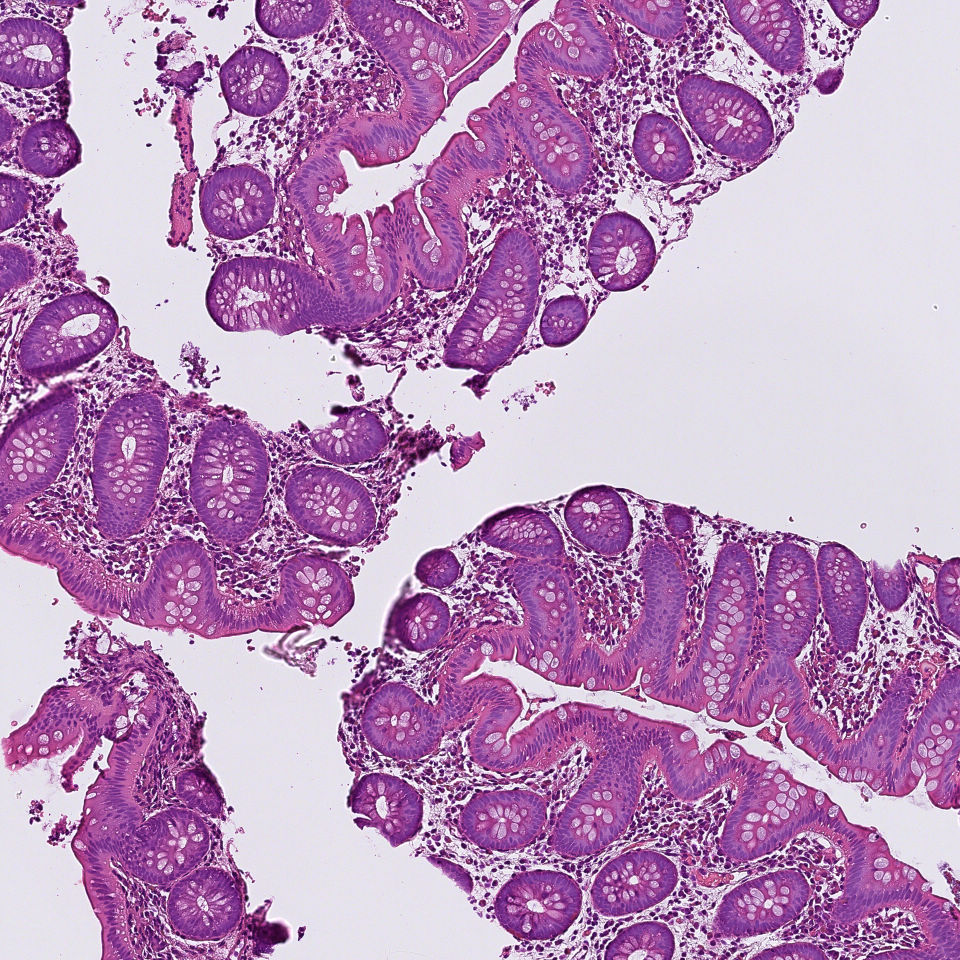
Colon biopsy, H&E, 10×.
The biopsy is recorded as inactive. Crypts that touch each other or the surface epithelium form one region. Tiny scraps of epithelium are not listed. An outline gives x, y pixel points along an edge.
Epithelium makes up about 55% of the tissue, in 42 regions, 14 cut by the border.
Epithelium:
0,105 0,148 11,138 15,127 13,118 9,112
0,24 0,81 37,90 67,75 71,50 62,32 26,17 6,19
60,119 46,119 30,126 20,144 21,159 26,168 49,179 74,168 82,155 78,136 67,122
159,55 155,62 157,68 161,70 156,79 162,87 176,87 188,96 194,94 197,90 197,83 205,75 204,64 201,61 196,61 190,66 177,71 166,68 167,57
682,0 558,0 553,18 522,39 513,62 515,79 469,115 466,129 433,161 420,189 403,191 389,205 369,213 366,222 359,215 330,211 335,197 350,186 340,152 347,151 363,168 409,157 441,118 448,96 475,80 465,69 530,5 528,0 460,0 467,24 452,31 395,0 346,0 347,17 399,76 403,98 393,114 340,124 288,185 310,245 330,280 297,262 273,257 224,262 206,291 206,308 226,332 262,330 282,336 316,325 358,326 391,305 406,267 431,289 450,287 464,269 469,247 463,198 480,180 506,170 513,141 543,180 561,193 575,193 588,181 594,161 591,139 557,98 550,75 601,81 617,70 614,44 595,6 604,5 646,35 667,41 686,26
247,46 236,51 221,67 219,79 229,107 257,118 270,114 282,103 290,77 276,54
255,0 255,18 261,29 272,37 291,41 322,29 332,10 328,0
644,115 635,127 632,142 636,161 658,181 675,183 685,179 693,168 694,157 683,132 658,112
689,76 679,86 677,99 696,134 715,151 745,163 757,161 771,145 775,133 772,118 762,102 733,83 718,81 705,74
722,0 732,26 769,66 785,75 801,68 805,34 790,0
827,0 836,16 855,29 871,20 880,4 880,0
15,244 0,244 0,305 12,291 26,285 36,275 38,267 33,252
0,172 0,233 20,221 29,207 29,193 23,182 16,176
248,164 220,169 200,190 202,221 220,238 235,241 263,229 274,213 276,198 269,179
519,229 507,229 496,239 489,266 447,338 444,361 453,369 481,374 498,370 523,343 534,321 541,258 536,243
607,214 597,222 591,233 588,267 606,290 608,287 638,287 656,265 658,253 654,238 640,220 626,212
114,308 92,291 67,294 47,304 19,343 18,361 23,372 35,379 47,379 89,362 115,338 120,325; excluding 99,317 97,328 86,335 62,334 63,325 79,316 95,314
576,295 564,295 554,299 543,312 540,333 547,345 563,347 575,341 585,330 589,313 583,301
0,436 0,546 54,569 63,588 89,613 149,629 185,630 212,640 257,631 290,635 312,625 330,627 354,606 355,592 347,575 320,552 292,558 282,572 278,593 254,606 241,604 218,588 207,554 194,542 167,546 140,584 109,581 23,513 24,505 55,481 75,442 78,401 71,388 55,387 22,411
146,391 121,397 101,422 94,442 95,525 103,536 115,540 136,534 147,522 169,451 162,402
222,418 203,431 189,469 190,495 208,530 236,544 257,530 270,462 255,430 238,419
300,468 291,476 285,493 285,506 295,523 321,540 343,548 366,539 377,520 369,492 357,480 333,468
373,411 362,406 337,407 332,411 336,419 308,437 311,447 321,457 341,465 355,465 376,456 384,449 388,436
365,704 361,726 366,739 382,754 399,760 430,754 446,730 462,723 472,710 479,717 470,737 470,755 495,772 546,766 574,744 584,743 593,752 594,767 560,814 552,836 557,851 570,857 603,851 626,832 649,763 657,765 674,794 684,800 733,784 737,801 720,839 729,858 745,863 799,834 821,835 845,859 844,887 832,912 836,920 848,925 883,909 903,909 925,934 925,943 915,949 864,959 959,959 955,906 935,894 917,869 896,859 877,831 852,823 826,794 796,780 778,764 727,739 702,749 695,733 679,723 580,702 547,711 512,733 524,706 509,680 479,671 486,658 515,662 558,685 592,692 622,691 637,684 651,699 705,712 722,723 750,728 774,719 797,748 840,780 902,797 923,779 934,805 959,814 958,669 937,682 905,749 904,728 917,691 916,675 910,670 892,680 869,725 853,736 843,736 810,702 798,658 812,634 819,605 838,655 857,647 869,606 861,561 839,543 821,547 816,560 793,541 772,550 763,596 766,660 743,685 758,595 754,562 744,547 730,544 718,553 699,644 691,663 680,670 690,584 677,544 658,537 643,551 640,616 607,651 584,634 563,574 566,551 557,525 547,513 528,505 507,508 486,520 481,536 489,546 517,557 511,579 523,624 484,630 468,639 440,672 434,704 401,682 379,685
480,433 464,436 452,444 449,452 449,461 455,469 460,469 467,465 475,453 483,448 485,440
575,492 564,507 564,518 573,536 600,554 613,556 624,551 631,542 634,521 623,498 608,485 588,486
667,505 664,509 664,521 669,531 676,538 687,537 694,527 690,513 682,506 675,504
431,593 418,593 400,601 392,612 390,626 393,633 410,651 421,653 437,646 451,626 446,603
425,554 416,566 416,576 422,583 432,588 443,589 450,587 459,578 461,566 452,552 447,549 435,549
903,564 897,564 891,569 876,568 873,571 872,581 879,602 891,612 898,610 908,600 912,590 913,573
948,560 938,571 935,579 935,604 942,623 959,637 959,557
143,666 76,686 54,686 5,746 8,764 18,767 74,750 61,771 62,786 70,793 77,789 73,776 101,739 112,743 107,766 88,789 71,842 101,926 101,959 138,959 129,942 123,897 111,862 147,883 163,885 197,865 211,841 208,827 195,812 175,807 146,818 133,800 133,784 166,698 162,684
185,769 176,779 176,790 180,798 205,813 215,814 221,809 224,801 215,777 208,769 201,766
222,869 202,868 172,889 167,912 171,923 186,937 214,940 238,925 241,918 238,889 233,877
356,782 349,794 349,804 360,825 374,828 396,846 420,831 424,804 413,787 386,773 368,774
429,860 430,864 468,892 472,889 473,882 469,873 459,865 441,857 432,857
543,798 522,789 475,795 461,813 461,828 485,850 515,851 531,843 543,828 548,814
516,874 495,900 495,914 501,925 515,938 545,941 564,934 583,904 576,883 552,870
675,865 652,850 632,850 619,856 595,879 591,890 595,908 607,916 619,917 653,907 667,898 677,885
803,875 784,869 735,888 718,908 718,929 728,938 746,939 774,932 798,917 811,894
676,942 667,926 641,922 622,930 608,945 604,959 672,959
828,959 819,947 808,942 773,946 750,959